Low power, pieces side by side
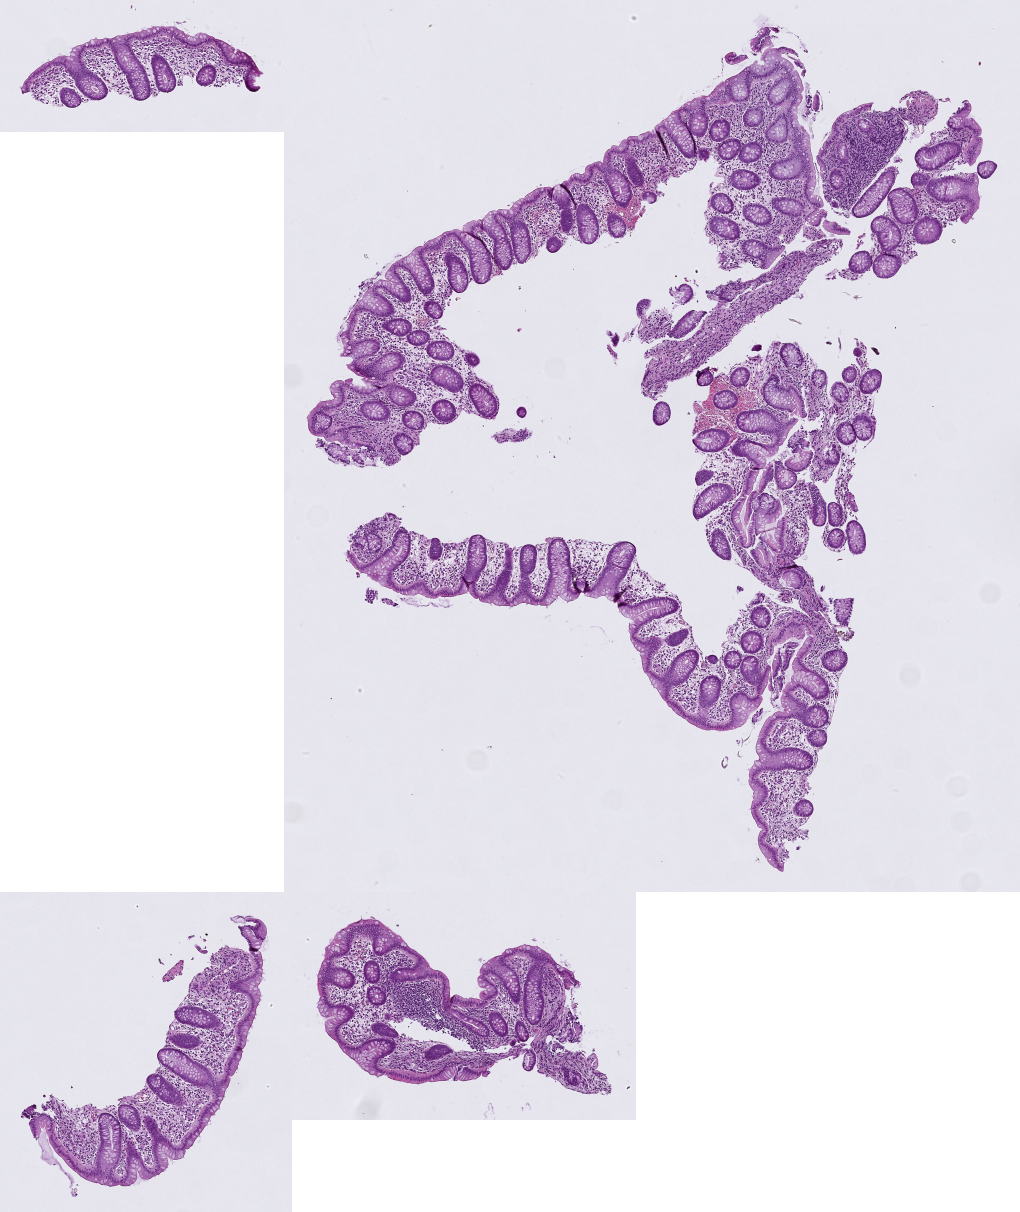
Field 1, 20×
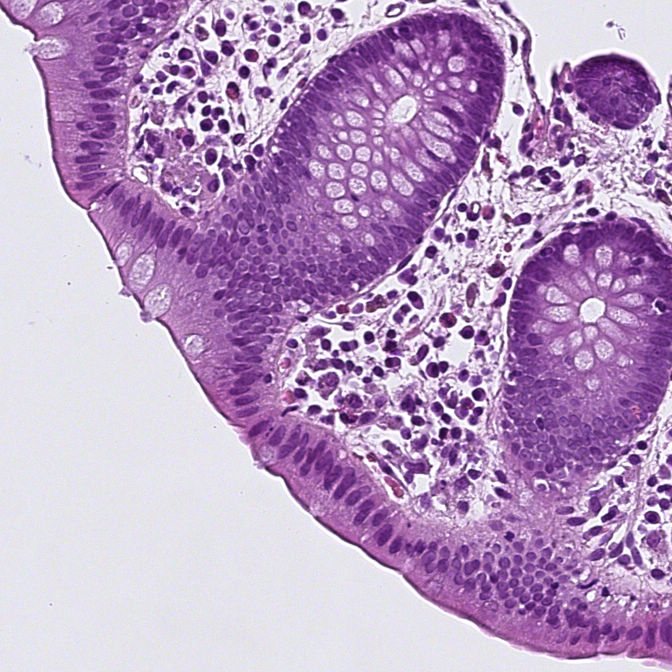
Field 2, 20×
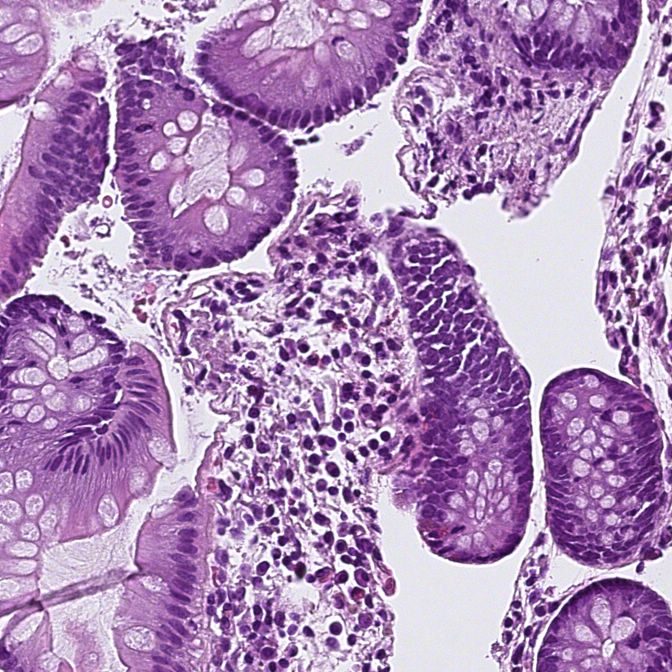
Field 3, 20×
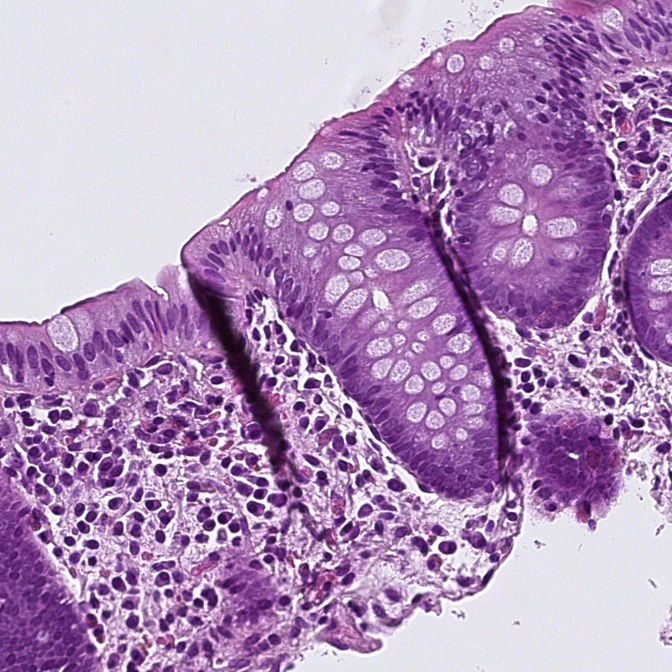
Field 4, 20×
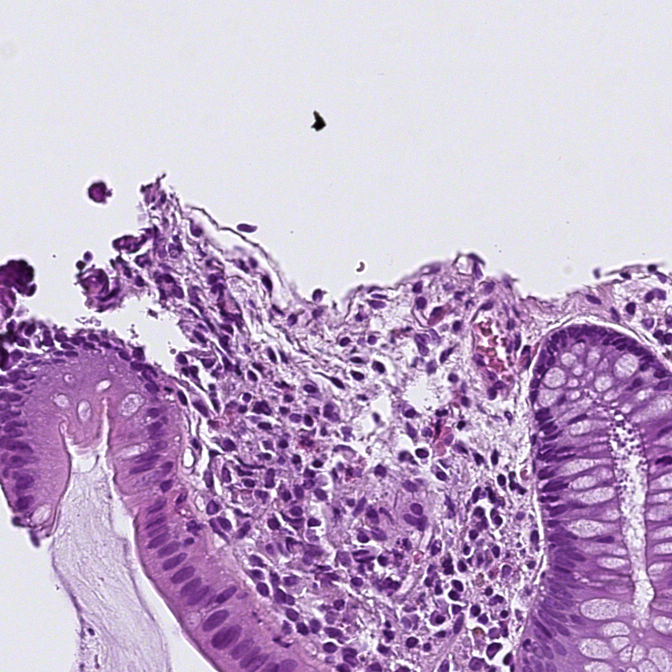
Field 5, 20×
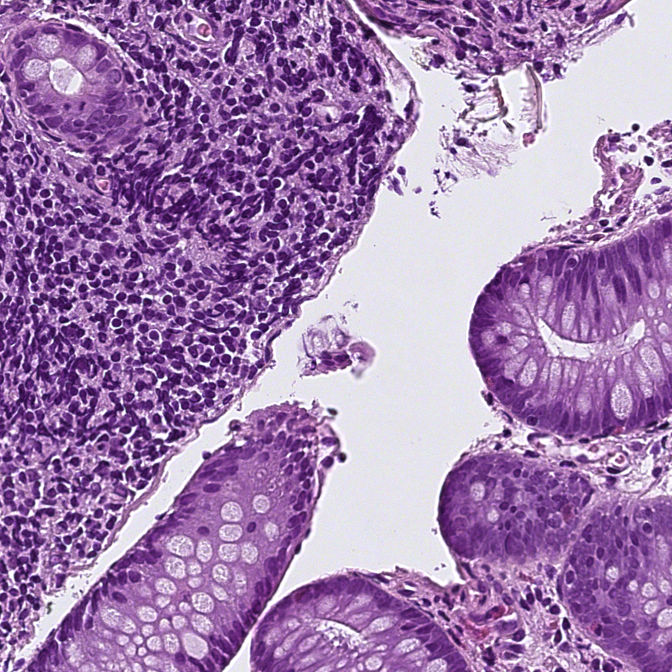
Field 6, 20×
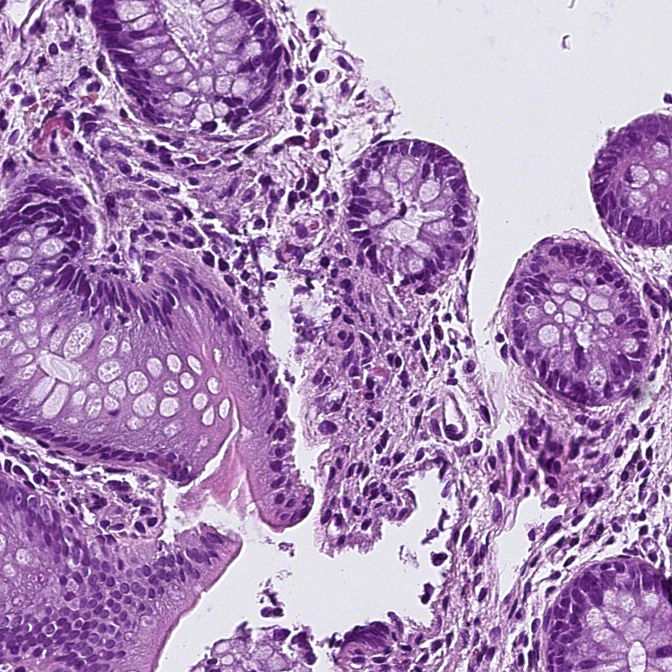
Endoscopic colon biopsy, H&E.
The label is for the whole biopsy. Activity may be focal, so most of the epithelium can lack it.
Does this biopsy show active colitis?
Inactive: the epithelium is free of neutrophils.